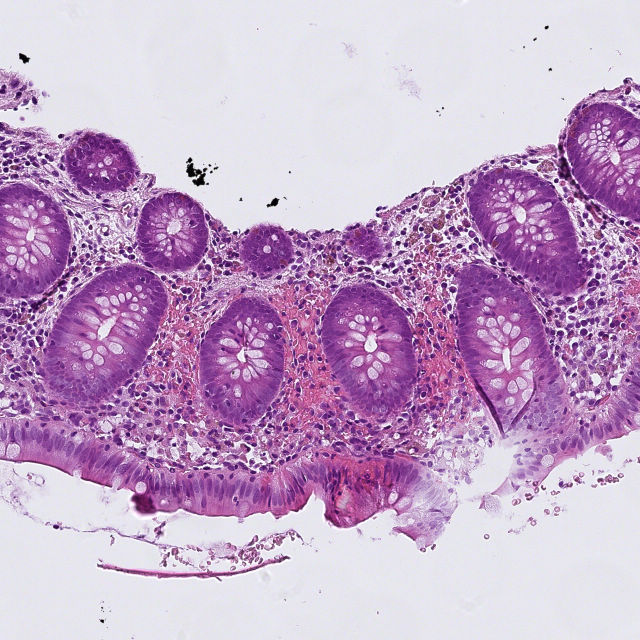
Colonic mucosa, H&E; the field is about 0.6 mm wide.
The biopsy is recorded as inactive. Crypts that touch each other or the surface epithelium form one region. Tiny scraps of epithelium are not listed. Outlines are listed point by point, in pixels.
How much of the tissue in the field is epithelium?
About 50%.
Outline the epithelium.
597,102 571,127 568,157 592,197 639,223 639,119 613,103
30,184 0,190 0,295 13,299 51,285 65,269 73,239 60,205
66,152 66,170 79,187 105,194 126,190 135,182 139,170 136,160 116,139 88,133
167,192 153,198 143,208 137,241 152,266 167,273 182,272 203,257 209,231 203,210 186,194
261,225 255,228 243,243 242,256 246,264 256,272 271,275 282,271 290,263 294,249 288,236 278,227
347,235 349,246 361,258 373,261 383,256 384,244 373,228 358,228
482,175 470,190 468,205 484,239 549,293 576,292 587,273 575,226 553,186 520,169 498,168
146,269 110,268 62,309 42,354 42,377 65,404 99,403 141,368 168,310 164,285
256,296 238,298 223,313 197,357 206,407 239,426 254,422 273,400 289,354 284,323
341,290 326,310 323,354 358,413 389,418 409,400 417,378 413,331 391,297 370,284
471,265 457,276 457,344 499,440 519,448 515,469 494,492 501,496 524,486 536,494 565,460 639,429 639,354 606,409 575,413 529,296 496,272
0,417 0,460 44,465 129,490 138,510 147,515 181,509 207,517 245,518 267,512 281,517 302,509 313,494 324,503 326,517 343,528 393,510 397,522 393,530 415,541 423,539 426,548 434,545 457,507 450,503 452,487 427,464 406,458 375,462 319,458 292,465 274,477 169,474 94,437 65,435 29,419